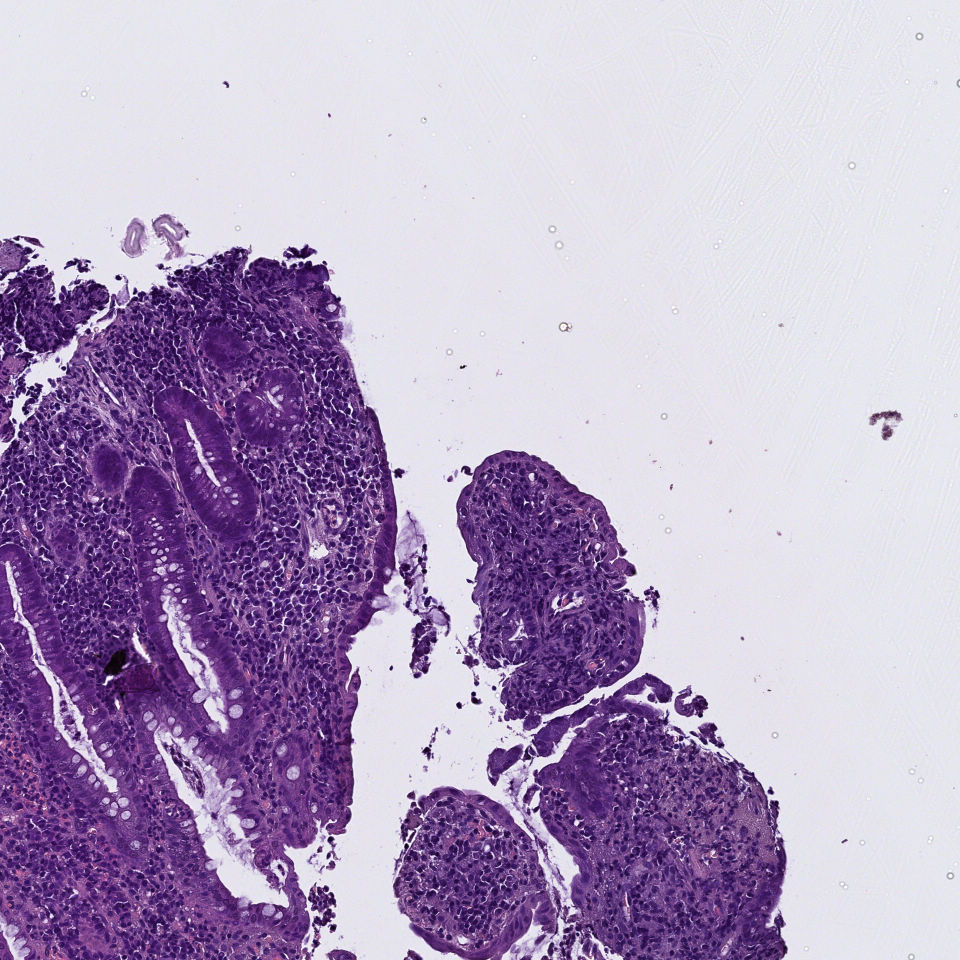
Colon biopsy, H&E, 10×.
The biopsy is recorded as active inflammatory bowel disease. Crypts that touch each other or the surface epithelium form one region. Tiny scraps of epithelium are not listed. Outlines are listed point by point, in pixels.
Epithelium:
211,327 202,342 205,352 219,367 230,372 239,369 245,364 249,355 246,344 236,330 228,325
283,370 265,370 237,399 238,425 252,442 262,446 287,441 306,415 300,385
301,264 295,280 300,294 312,303 319,323 334,338 341,340 344,331 340,321 341,299 328,284 327,263 314,265 308,261
98,448 94,453 92,459 93,473 98,483 105,490 115,492 125,481 127,466 117,451 108,446
371,407 364,411 377,449 384,511 374,546 374,578 338,641 337,686 345,701 337,738 341,787 323,797 313,785 309,740 298,733 279,738 271,756 283,808 274,828 265,825 242,770 243,752 259,722 254,692 200,591 175,493 161,473 148,467 133,473 125,492 147,638 185,701 181,705 143,664 128,679 125,706 141,765 163,809 168,860 200,909 293,943 303,940 311,920 286,849 305,847 320,829 340,831 351,819 352,722 362,679 347,654 374,615 391,607 385,587 398,571 397,498 381,425; excluding 159,736 176,736 216,776 220,786 219,802 238,819 253,850 252,866 266,876 272,888 286,896 286,906 235,897 220,880 198,831 195,815 180,798 156,742; excluding 175,632 187,633 194,649 206,658 208,666 218,683 228,722 226,728 219,728 205,707 204,701 207,693 199,685 196,677 188,670 174,645 173,635
165,390 156,398 155,411 170,437 181,487 218,539 237,547 255,524 255,488 235,462 215,413 183,389
524,451 505,450 489,454 474,470 472,480 460,491 455,503 457,527 466,552 477,566 474,576 466,580 473,585 470,599 477,606 482,620 481,641 477,651 493,670 521,664 538,647 542,635 540,620 531,600 523,596 517,602 509,599 495,602 492,599 493,554 476,531 469,507 470,496 487,470 515,467 549,487 577,512 586,516 597,529 607,547 601,562 607,573 621,578 636,573 633,563 625,557 628,551 619,541 604,504 594,495 582,491 551,464 528,464
8,544 0,548 0,641 23,690 34,745 115,849 137,862 150,831 134,766 103,696 65,647 32,560; excluding 34,641 40,649 47,667 62,682 69,697 77,707 82,717 82,723 88,741 94,753 101,759 106,771 116,782 116,790 114,792 111,792 97,775 93,764 70,745 57,727 54,694 46,677 36,664 36,655 33,647
66,525 55,532 53,546 57,555 65,563 72,564 78,557 80,541 73,528
637,596 632,596 624,601 624,621 628,635 628,648 619,659 601,674 598,679 598,685 601,688 609,687 625,677 640,661 647,623 646,603
520,746 508,750 496,748 488,756 487,769 490,772 489,780 494,786 497,784 500,776 521,758 523,751
655,676 646,675 631,681 600,706 587,705 571,714 554,718 544,727 534,741 542,757 550,756 571,730 574,736 561,759 541,771 541,781 545,785 565,790 581,810 588,813 603,812 610,800 599,774 597,755 614,715 632,715 651,723 662,718 662,711 635,699 647,687 654,689 661,703 671,699 671,688
684,689 675,700 673,706 675,710 682,716 702,717 708,708 708,702 701,695 697,695 691,702 686,703 685,699 691,695 692,691 690,689
0,877 0,959 42,959 43,952 5,904 6,890
421,796 418,799 418,805 412,808 405,816 405,824 411,829 420,826 426,813 435,803 443,798 453,798 462,803 484,808 489,811 511,835 526,856 530,867 534,893 515,914 508,918 505,926 485,946 476,950 462,950 451,943 437,938 425,928 411,922 408,924 408,927 435,950 445,954 455,953 463,959 502,959 501,957 528,932 531,926 538,926 540,930 539,935 534,941 536,944 552,934 557,926 557,914 548,894 544,868 539,853 522,827 504,807 484,794 467,795 454,787 443,787 426,796
541,793 539,795 539,814 542,823 549,833 573,857 580,870 579,874 570,882 571,900 579,907 583,904 594,869 585,849 559,824 545,795
781,837 776,839 775,844 778,861 768,867 764,878 759,883 755,898 741,912 738,931 743,942 750,946 772,944 779,941 785,923 781,915 774,919 770,927 767,926 781,895 788,859
Epithelium makes up about 30% of the tissue, in 17 regions, 3 cut by the border.